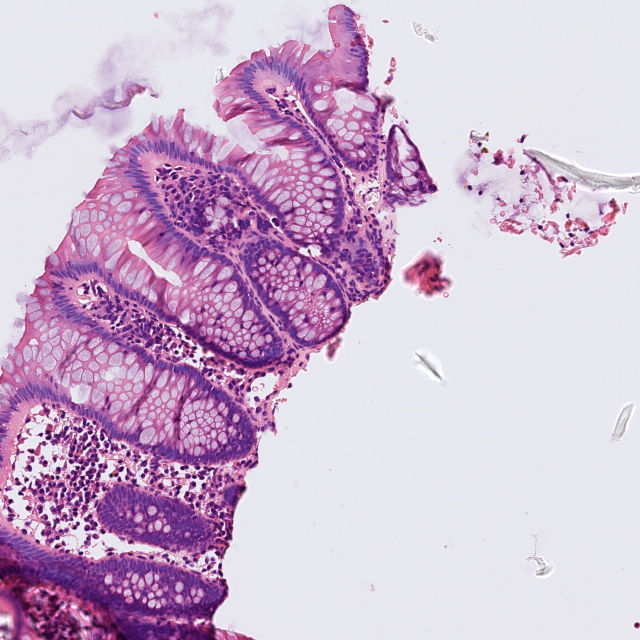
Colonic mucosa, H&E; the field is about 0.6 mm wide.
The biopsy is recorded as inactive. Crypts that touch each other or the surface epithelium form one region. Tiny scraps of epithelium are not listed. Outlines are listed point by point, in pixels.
Epithelium makes up about 60% of the tissue, in 6 regions, 1 cut by the border.
Epithelium:
(349, 6) (329, 12) (331, 50) (312, 53) (291, 40) (257, 51) (220, 88) (217, 112) (228, 121) (242, 117) (262, 154) (237, 148) (217, 158) (217, 138) (182, 116) (153, 123) (114, 153) (72, 209) (0, 375) (0, 616) (11, 619) (10, 639) (44, 639) (26, 617) (32, 589) (61, 593) (117, 622) (88, 628) (85, 639) (254, 639) (193, 624) (212, 619) (227, 598) (213, 580) (125, 554) (91, 560) (50, 550) (6, 521) (1, 494) (20, 428) (35, 408) (65, 409) (108, 437) (173, 463) (220, 465) (253, 449) (256, 427) (226, 391) (194, 366) (162, 360) (109, 330) (79, 300) (79, 288) (104, 284) (245, 368) (262, 369) (282, 357) (283, 340) (236, 264) (179, 229) (158, 193) (155, 172) (174, 164) (232, 176) (292, 243) (330, 258) (345, 234) (340, 174) (309, 129) (283, 115) (261, 83) (273, 80) (291, 93) (348, 168) (374, 170) (385, 104) (369, 88) (370, 55) (360, 17); excluding (128, 242) (131, 240) (138, 242) (152, 260) (160, 265) (163, 269) (167, 271) (173, 271) (179, 277) (181, 284) (179, 286) (176, 286) (169, 282) (165, 278) (157, 276) (145, 260) (131, 252); excluding (335, 92) (340, 89) (346, 89) (354, 93) (358, 98) (370, 102) (373, 105) (373, 108) (368, 110) (360, 104) (355, 105) (349, 111) (341, 113) (336, 101)
(394, 123) (386, 140) (385, 176) (400, 195) (417, 198) (431, 192) (434, 186) (419, 148) (406, 128)
(213, 190) (195, 204) (190, 228) (193, 234) (202, 238) (231, 238) (237, 232) (238, 210) (235, 200) (228, 192)
(249, 242) (240, 257) (244, 271) (291, 339) (313, 350) (336, 338) (351, 313) (331, 274) (311, 256) (279, 240) (259, 237)
(360, 247) (354, 253) (351, 268) (355, 274) (364, 280) (374, 280) (378, 275) (375, 259) (367, 248)
(97, 506) (100, 523) (108, 531) (151, 546) (201, 553) (216, 535) (210, 521) (191, 506) (129, 484) (112, 488)